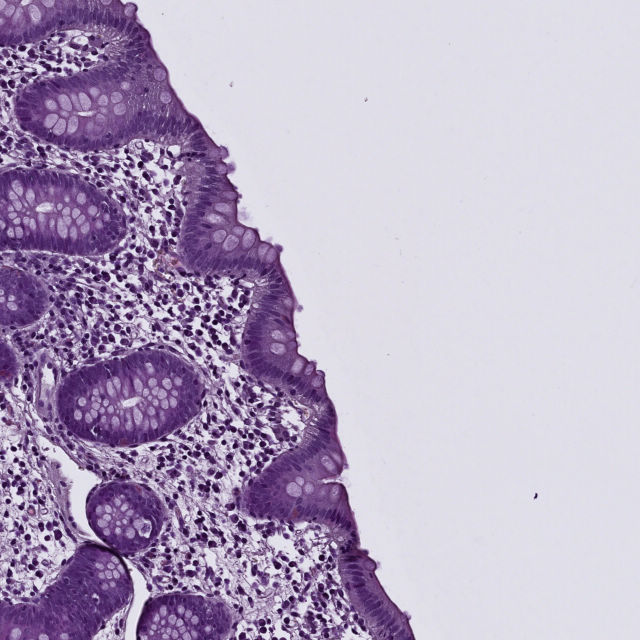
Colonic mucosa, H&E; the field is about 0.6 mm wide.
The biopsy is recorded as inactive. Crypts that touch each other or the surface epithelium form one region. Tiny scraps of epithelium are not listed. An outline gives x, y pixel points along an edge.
Epithelium makes up about 45% of the tissue, in 7 regions, 6 cut by the border.
Epithelium:
(0, 0) (0, 45) (82, 32) (98, 35) (107, 47) (104, 62) (25, 89) (14, 103) (20, 125) (68, 151) (106, 151) (136, 140) (177, 148) (174, 157) (181, 164) (187, 199) (179, 244) (185, 266) (201, 274) (239, 276) (252, 285) (242, 339) (245, 367) (287, 391) (301, 406) (304, 429) (300, 443) (249, 484) (243, 499) (246, 511) (324, 527) (337, 546) (348, 599) (374, 639) (415, 639) (409, 617) (385, 592) (377, 564) (361, 545) (342, 482) (346, 456) (325, 375) (299, 351) (298, 302) (281, 251) (241, 221) (240, 196) (230, 178) (234, 170) (172, 87) (137, 8) (121, 0)
(0, 175) (1, 250) (98, 256) (126, 235) (118, 204) (75, 175) (52, 169)
(0, 340) (0, 382) (3, 382) (15, 376) (18, 369) (18, 363) (13, 351) (6, 343)
(0, 269) (0, 325) (23, 327) (39, 320) (48, 305) (44, 286) (24, 272)
(202, 383) (184, 359) (145, 350) (73, 373) (57, 392) (56, 408) (75, 436) (110, 448) (133, 447) (165, 437) (196, 416)
(162, 501) (135, 483) (100, 489) (86, 507) (100, 542) (82, 545) (37, 603) (0, 601) (0, 639) (93, 639) (128, 604) (134, 590) (128, 556) (158, 536) (167, 516)
(135, 639) (225, 639) (232, 617) (222, 601) (170, 593) (156, 597) (144, 606)